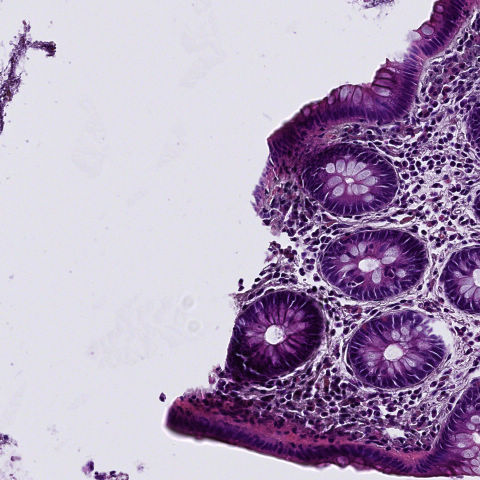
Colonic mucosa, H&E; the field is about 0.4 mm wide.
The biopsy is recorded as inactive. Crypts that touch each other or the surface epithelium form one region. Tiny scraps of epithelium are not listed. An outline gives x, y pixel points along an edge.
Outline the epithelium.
(479, 0) (438, 0) (407, 49) (389, 60) (371, 82) (335, 89) (324, 99) (305, 106) (269, 139) (266, 165) (252, 192) (253, 209) (260, 211) (278, 181) (295, 184) (340, 217) (356, 217) (386, 207) (398, 187) (393, 167) (362, 145) (328, 146) (325, 139) (331, 129) (342, 124) (386, 125) (405, 116) (418, 91) (424, 63) (453, 41)
(332, 243) (320, 260) (321, 271) (359, 302) (381, 303) (409, 292) (422, 280) (429, 261) (421, 241) (397, 228) (360, 229)
(471, 246) (452, 256) (441, 281) (454, 307) (479, 316) (479, 246)
(479, 477) (479, 378) (462, 395) (433, 449) (420, 457) (405, 457) (361, 443) (314, 444) (239, 426) (212, 412) (179, 403) (167, 416) (167, 426) (180, 435) (222, 442) (306, 467) (350, 466) (359, 472) (374, 470) (418, 479)
(314, 300) (304, 293) (281, 290) (253, 302) (233, 328) (227, 357) (231, 373) (257, 384) (290, 373) (311, 359) (325, 332) (324, 318)
(421, 313) (404, 310) (374, 318) (353, 335) (347, 360) (360, 380) (374, 388) (402, 390) (439, 368) (447, 348)
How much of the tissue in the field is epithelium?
About 45%.